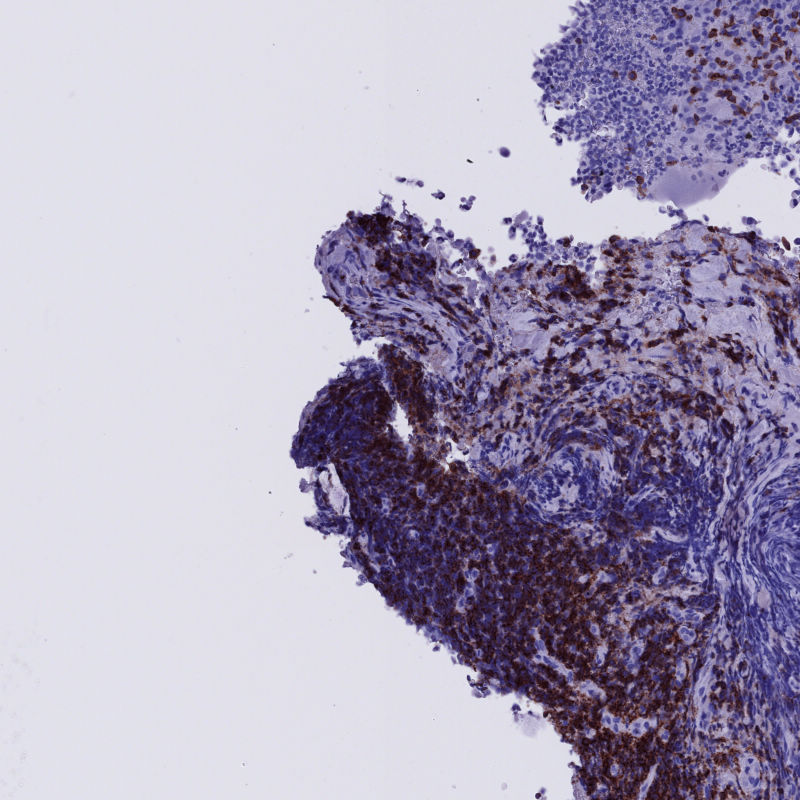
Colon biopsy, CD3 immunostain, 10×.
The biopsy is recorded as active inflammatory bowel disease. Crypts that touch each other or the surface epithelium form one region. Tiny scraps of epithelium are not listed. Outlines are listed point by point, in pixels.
There is no epithelium in this field.